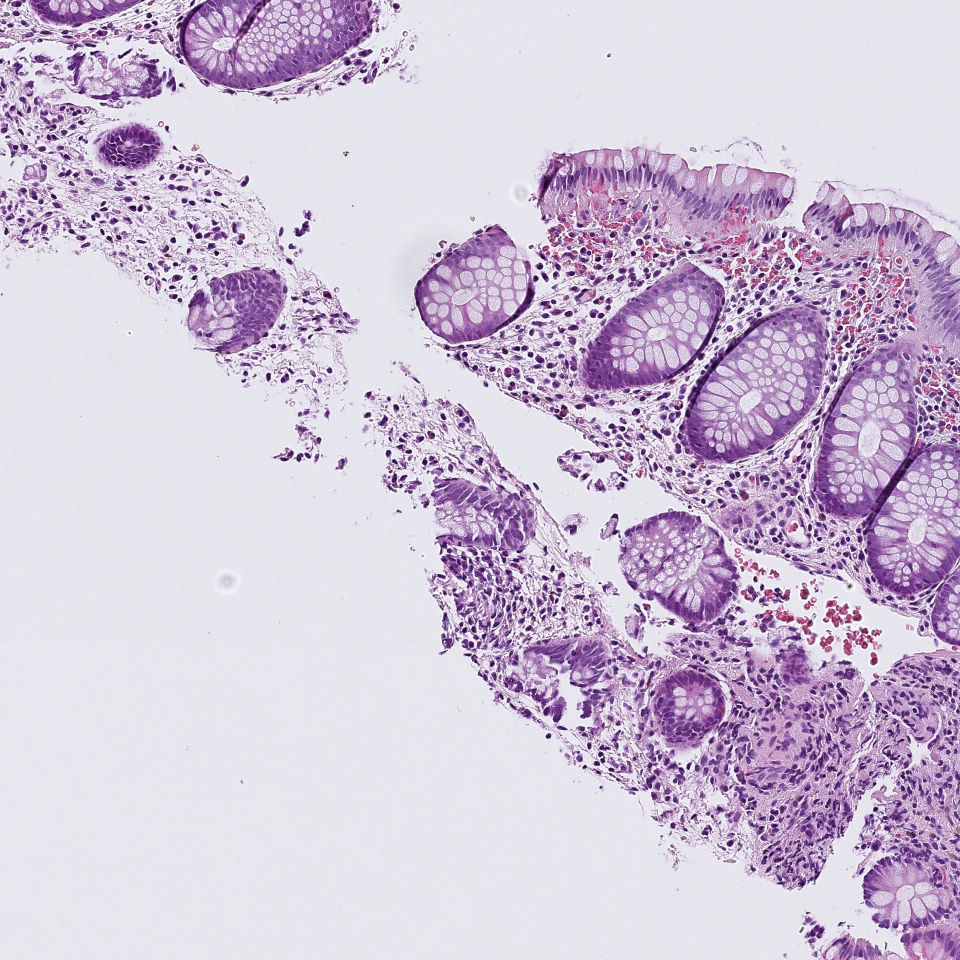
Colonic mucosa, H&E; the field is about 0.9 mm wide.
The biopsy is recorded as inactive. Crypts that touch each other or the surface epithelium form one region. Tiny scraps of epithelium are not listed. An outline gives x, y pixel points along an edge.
Epithelium:
34,11 45,21 60,26 77,27 118,14 146,0 29,0
68,60 68,70 77,85 97,98 143,98 160,93 161,79 150,62 132,59 119,68 101,68 97,76 92,73 94,62 85,54 75,54
110,130 100,141 97,152 99,160 107,167 135,172 146,168 160,155 162,142 152,130 142,125 125,125
179,45 202,77 251,91 338,59 358,44 371,15 362,0 208,0 184,19
499,227 448,254 415,288 421,318 447,342 458,344 489,337 512,324 532,304 536,292 532,267
540,183 545,195 569,201 579,196 650,190 673,210 684,228 708,234 734,232 747,221 774,219 795,195 795,188 787,186 789,177 749,168 742,182 725,184 722,165 696,169 684,160 673,168 671,154 638,146 628,153 630,165 619,149 558,155 544,165
815,200 806,215 822,231 843,242 893,246 910,261 929,300 925,319 937,335 959,351 959,274 954,272 959,246 946,255 940,246 948,239 947,234 935,230 911,209 866,204 866,218 860,223 855,206 848,200 833,204 828,195
276,273 243,270 213,280 209,291 200,289 188,306 190,329 224,355 257,343 285,306 287,289
723,286 688,264 631,299 590,346 581,371 585,384 613,392 649,387 690,371 718,325
816,314 787,308 755,320 711,361 685,413 697,456 727,464 788,435 812,410 828,344
901,341 859,364 836,391 813,484 831,514 865,519 870,569 881,586 906,597 936,585 959,558 959,448 917,441 916,352; excluding 949,481 952,485 943,497 943,502 941,504 933,503 926,507 925,512 929,518 930,530 925,534 921,542 914,545 910,541 908,534 918,513 911,509 913,503 909,497 913,494 915,487 931,487 934,481; excluding 874,421 880,428 880,441 875,454 866,458 859,451 860,433 866,422
434,481 436,520 449,529 438,537 440,542 522,554 536,540 535,512 517,493 502,494 460,478
627,530 618,562 627,583 648,599 699,623 718,616 736,595 740,576 725,540 699,516 668,511
526,646 522,653 525,669 503,680 504,687 517,695 530,697 540,706 542,714 556,724 567,710 567,702 559,694 557,676 568,673 571,684 582,688 587,697 582,715 589,717 602,692 592,686 599,681 608,663 603,643 592,638 561,641 550,635
959,571 941,589 934,601 931,614 931,626 935,634 942,641 959,647
692,670 665,679 654,699 660,732 668,745 679,750 698,747 726,711 721,687 709,676
801,647 798,647 787,656 782,668 784,680 792,686 802,685 810,678 810,666
876,863 862,885 866,906 875,910 873,921 902,935 909,959 959,959 959,932 928,928 955,903 943,872 925,852 908,847
823,954 824,959 888,959 889,957 878,946 865,939 856,939 848,935 835,939
Epithelium makes up about 35% of the tissue, in 19 regions, 7 cut by the border.